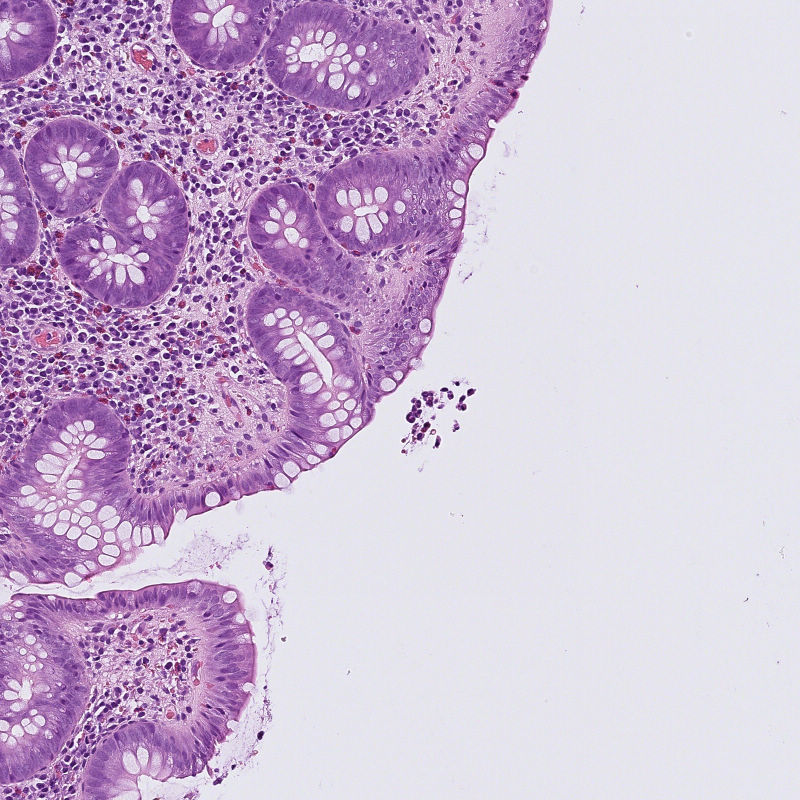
Colonic mucosa, H&E; the field is about 0.7 mm wide.
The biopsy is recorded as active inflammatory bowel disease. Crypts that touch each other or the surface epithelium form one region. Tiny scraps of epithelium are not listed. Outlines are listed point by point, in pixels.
Epithelium:
551,0 527,0 505,26 494,76 428,149 362,155 318,187 324,225 346,249 367,253 420,244 425,257 398,292 381,293 363,261 330,242 298,187 275,184 252,203 248,232 265,265 358,309 369,327 364,364 319,301 281,284 260,288 247,305 247,330 286,387 284,430 249,468 153,498 130,485 130,439 117,417 94,398 60,401 0,479 0,510 21,541 14,550 0,547 1,577 19,574 38,588 64,585 68,573 87,581 152,543 158,530 167,534 178,513 189,518 278,490 277,477 287,464 302,472 316,467 372,421 375,405 403,383 427,345 464,238 469,181 495,131 489,122 498,123 515,106 544,44; excluding 300,332 304,333 329,363 332,370 332,379 330,386 325,382 314,359 299,340 298,334
45,0 0,0 0,22 10,23 6,35 0,38 0,83 26,76 49,59 57,22
80,119 50,123 33,137 26,153 26,168 38,195 61,217 93,206 120,160 113,141
171,9 174,36 199,65 224,71 245,64 264,43 265,66 279,88 332,110 353,111 400,97 420,82 430,64 431,51 421,32 361,17 332,3 307,3 290,11 266,42 271,0 174,0
0,143 0,265 8,267 34,252 39,222 19,164
148,163 125,168 108,190 102,208 109,226 74,229 57,256 84,290 130,309 152,303 170,288 191,225 180,188
240,592 202,579 87,598 16,592 0,606 0,784 22,782 51,762 90,697 90,679 64,626 159,609 184,611 203,636 204,687 196,712 183,727 144,721 117,731 91,760 83,799 117,799 141,775 181,779 202,772 256,684 258,653
Epithelium makes up about 50% of the tissue, in 7 regions, 5 cut by the border.